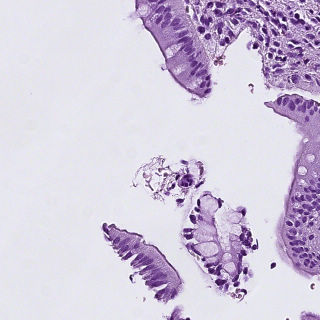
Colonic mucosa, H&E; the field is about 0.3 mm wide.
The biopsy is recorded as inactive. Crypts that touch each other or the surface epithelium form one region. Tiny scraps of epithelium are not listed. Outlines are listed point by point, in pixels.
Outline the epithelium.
135,0 137,12 159,45 172,77 194,96 207,98 213,89 211,65 181,1
283,94 264,104 293,122 303,140 277,228 278,247 295,270 319,277 319,102
108,228 106,238 120,258 130,262 135,273 162,301 175,297 182,282 160,251 136,234 114,226
208,190 197,199 188,217 192,226 186,227 180,238 187,253 214,278 214,286 227,292 231,287 238,289 241,277 251,274 244,258 254,251 250,247 252,232 247,226 247,209 239,205 225,213 230,229 221,235 215,213 224,200
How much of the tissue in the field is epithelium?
About 50%.